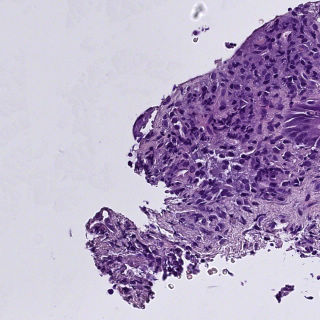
Colon biopsy, H&E, 10×.
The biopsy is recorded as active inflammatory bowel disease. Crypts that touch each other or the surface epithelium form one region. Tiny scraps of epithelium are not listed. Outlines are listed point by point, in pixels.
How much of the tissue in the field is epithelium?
Under 5%.
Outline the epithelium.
(294, 106) (285, 117) (284, 133) (299, 145) (319, 149) (319, 100)